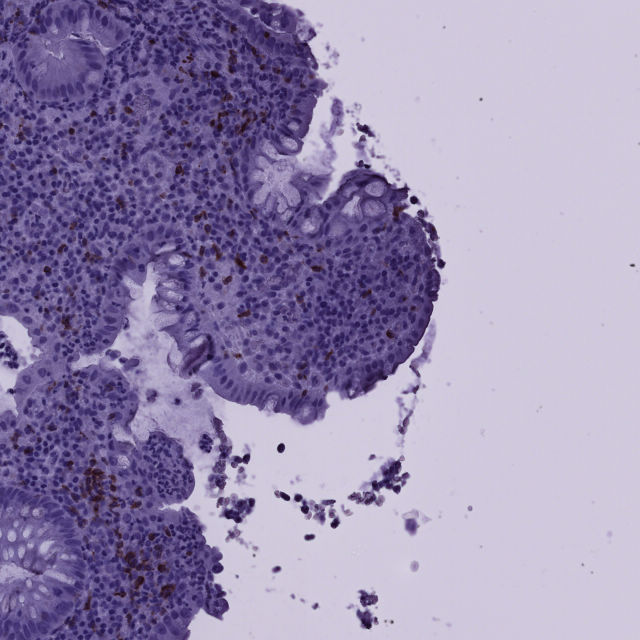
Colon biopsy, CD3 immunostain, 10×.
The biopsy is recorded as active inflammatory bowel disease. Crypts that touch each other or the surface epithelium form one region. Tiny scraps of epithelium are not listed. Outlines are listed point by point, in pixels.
Epithelium:
91,1 50,3 15,41 12,54 17,74 38,97 84,96 103,70 103,49 116,48 128,38 126,27
208,0 262,51 296,66 290,102 272,125 255,131 240,150 239,179 245,204 259,219 283,228 320,253 354,247 364,235 387,222 399,195 381,174 354,170 329,198 324,197 335,174 332,122 319,133 320,141 313,151 301,156 317,102 330,89 308,44 312,30 294,9 273,0
160,224 143,231 116,259 97,323 76,346 47,333 21,305 0,298 0,317 17,320 26,329 32,362 19,373 11,391 16,405 21,408 45,382 61,374 89,384 108,406 103,430 110,470 128,493 144,502 150,518 175,522 179,513 161,507 180,503 191,494 195,485 192,463 180,442 142,413 139,391 123,372 101,360 93,362 136,319 135,303 148,283 153,293 145,307 154,335 165,342 164,360 175,375 196,378 230,402 285,414 302,425 321,419 328,402 324,390 298,389 258,378 235,359 218,335 218,323 209,306 199,299 196,261 184,233 175,225
0,484 0,639 37,639 79,600 87,556 74,521 50,497
197,609 190,605 171,611 153,627 144,639 187,639 189,626
211,584 208,586 208,615 213,619 222,621 230,611 228,595 225,590 218,589
210,545 208,547 208,569 213,575 220,575 225,570 223,563 224,554 217,545
Epithelium makes up about 30% of the tissue, in 7 regions, 5 cut by the border.